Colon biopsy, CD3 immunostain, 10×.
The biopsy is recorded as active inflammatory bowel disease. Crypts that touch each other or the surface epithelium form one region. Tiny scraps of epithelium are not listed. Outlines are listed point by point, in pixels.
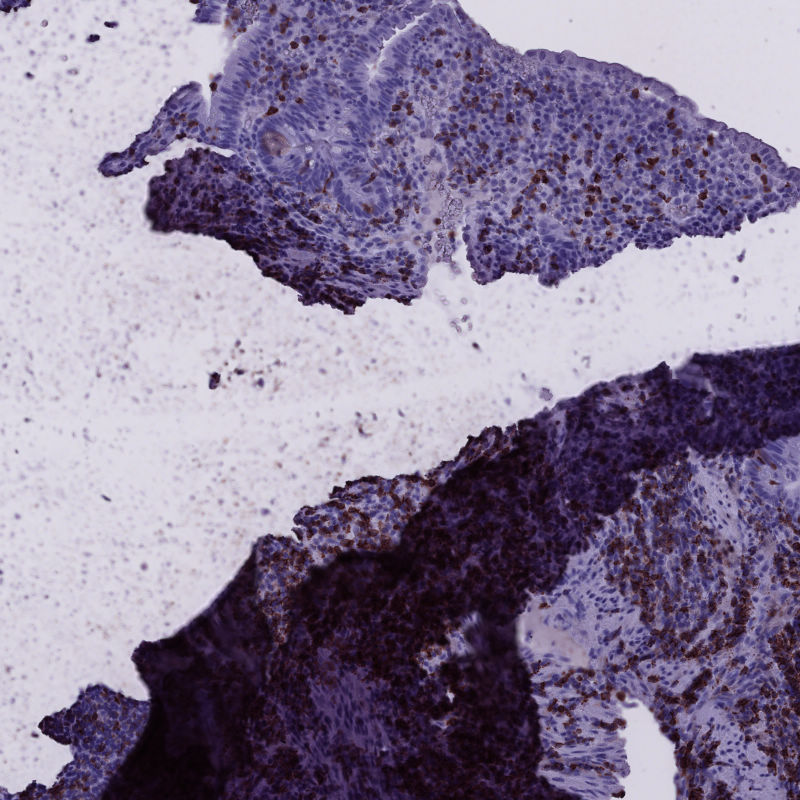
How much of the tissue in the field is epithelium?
About 10%.
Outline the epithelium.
302,0 269,0 263,6 255,24 225,61 222,73 211,86 208,100 193,82 184,85 166,100 167,107 178,109 203,143 221,150 237,147 251,89 264,68 280,26 297,16
453,9 410,0 359,33 341,55 337,75 310,81 265,120 256,136 265,168 289,187 330,196 354,216 381,215 390,198 369,161 370,147 417,65 417,46 458,24
525,52 526,59 532,64 583,68 601,77 615,79 635,91 647,92 679,109 693,121 699,122 716,142 727,143 745,155 753,157 769,175 791,182 799,189 799,167 789,166 775,147 748,132 730,127 723,121 700,115 695,102 679,94 670,84 653,76 645,76 619,62 580,56 571,50 559,52 546,48 531,48
766,439 747,468 749,483 759,498 799,527 799,435